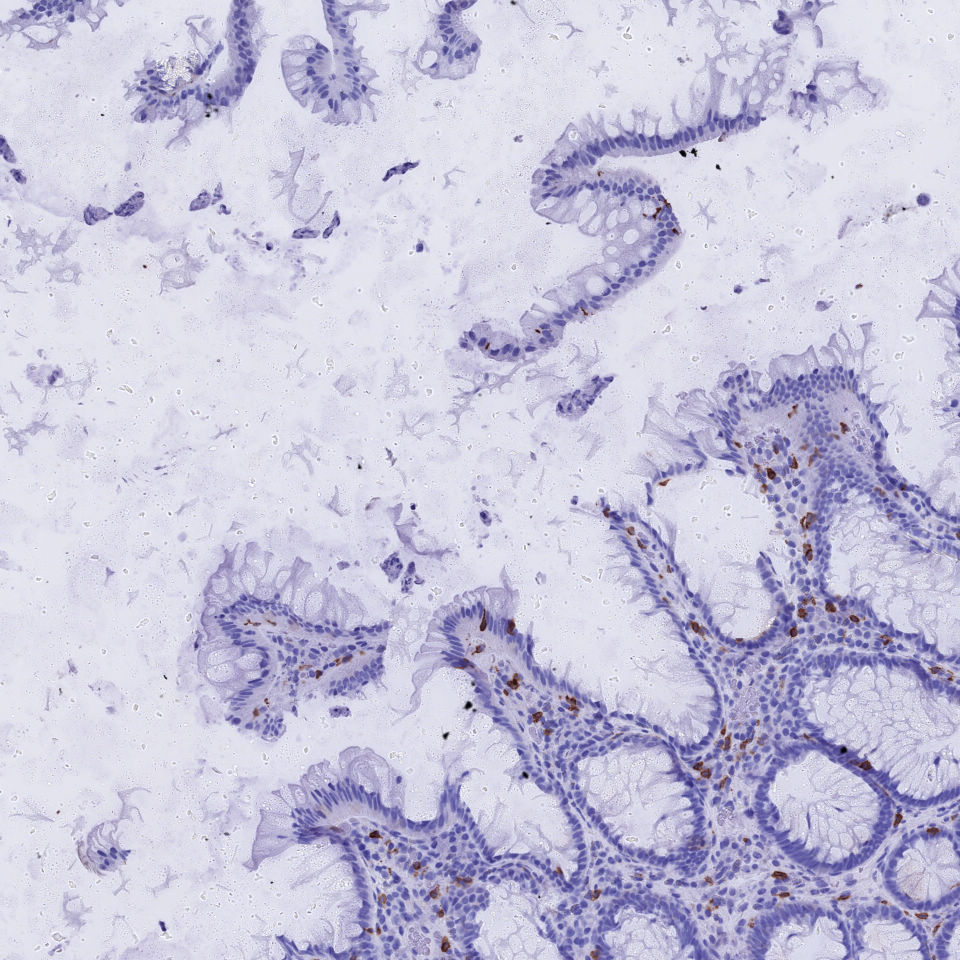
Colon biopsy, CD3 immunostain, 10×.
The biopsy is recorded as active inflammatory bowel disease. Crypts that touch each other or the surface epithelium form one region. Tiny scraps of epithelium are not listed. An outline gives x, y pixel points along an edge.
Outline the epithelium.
(0, 37) (19, 33) (31, 50) (56, 50) (59, 40) (71, 35) (70, 24) (82, 21) (96, 31) (108, 16) (109, 1) (123, 6) (131, 0) (25, 0) (29, 8) (22, 6) (0, 19)
(256, 0) (231, 1) (224, 44) (207, 38) (203, 52) (180, 59) (170, 55) (164, 62) (148, 55) (133, 81) (124, 85) (124, 100) (137, 99) (130, 112) (132, 121) (151, 126) (177, 119) (179, 125) (170, 141) (188, 144) (194, 129) (237, 106) (254, 79) (268, 38)
(320, 0) (332, 44) (329, 47) (310, 34) (293, 38) (279, 62) (284, 85) (302, 108) (309, 108) (327, 126) (358, 126) (365, 118) (377, 122) (379, 110) (371, 98) (385, 93) (372, 85) (379, 75) (362, 54) (364, 46) (355, 45) (357, 18) (353, 15) (364, 11) (376, 17) (387, 11) (389, 4) (381, 0)
(479, 0) (448, 0) (430, 19) (431, 30) (410, 63) (401, 64) (399, 84) (405, 91) (410, 87) (415, 90) (416, 82) (424, 75) (432, 80) (459, 81) (476, 71) (482, 40) (463, 16)
(830, 4) (801, 0) (795, 7) (791, 0) (779, 0) (771, 27) (781, 41) (761, 41) (752, 72) (739, 83) (717, 63) (739, 59) (748, 50) (744, 45) (736, 51) (724, 48) (709, 62) (708, 87) (689, 89) (689, 113) (681, 116) (674, 109) (669, 129) (660, 130) (662, 117) (651, 118) (637, 110) (631, 112) (628, 126) (621, 117) (609, 121) (602, 113) (595, 120) (588, 114) (579, 123) (568, 124) (530, 177) (529, 206) (550, 223) (576, 225) (583, 236) (598, 239) (600, 259) (550, 289) (544, 298) (554, 306) (547, 309) (535, 303) (519, 318) (518, 331) (497, 328) (481, 315) (461, 333) (458, 349) (489, 362) (512, 365) (515, 373) (526, 369) (525, 380) (537, 387) (539, 404) (551, 404) (558, 418) (576, 422) (586, 415) (615, 376) (593, 373) (598, 358) (579, 352) (575, 361) (582, 380) (569, 387) (568, 377) (559, 375) (554, 364) (540, 365) (539, 360) (561, 347) (568, 325) (588, 323) (653, 279) (685, 238) (661, 183) (642, 169) (613, 168) (612, 162) (669, 156) (704, 142) (724, 142) (746, 134) (767, 120) (772, 111) (770, 99) (783, 92) (787, 117) (794, 123) (806, 119) (804, 128) (811, 132) (813, 118) (822, 114) (827, 119) (830, 109) (839, 104) (820, 85) (825, 76) (833, 78) (839, 71) (830, 62) (820, 63) (799, 89) (800, 82) (789, 78) (788, 61) (799, 25) (815, 23)
(682, 2) (686, 12) (693, 1) (697, 0) (699, 2) (698, 8) (703, 16) (698, 19) (698, 28) (705, 24) (711, 26) (717, 24) (718, 21) (715, 15) (715, 10) (709, 0) (684, 0)
(959, 255) (954, 258) (949, 268) (931, 281) (932, 287) (923, 299) (917, 316) (919, 320) (924, 318) (934, 318) (938, 322) (941, 319) (946, 320) (942, 323) (942, 339) (946, 344) (944, 360) (948, 369) (938, 377) (942, 395) (938, 400) (932, 399) (929, 405) (932, 408) (932, 415) (935, 418) (941, 417) (944, 421) (938, 426) (939, 429) (944, 430) (954, 438) (954, 444) (948, 451) (948, 456) (959, 458) (959, 376) (949, 388) (944, 379) (949, 375) (959, 374)
(873, 321) (857, 325) (860, 347) (840, 327) (819, 348) (783, 353) (764, 372) (733, 360) (710, 390) (680, 392) (670, 412) (650, 396) (641, 432) (654, 437) (652, 448) (632, 465) (632, 474) (646, 479) (640, 480) (644, 494) (630, 490) (625, 499) (612, 489) (618, 496) (613, 504) (606, 493) (577, 510) (607, 526) (603, 542) (614, 550) (605, 571) (621, 587) (631, 587) (628, 602) (645, 599) (639, 604) (649, 607) (638, 610) (640, 617) (660, 614) (662, 635) (685, 648) (646, 664) (658, 674) (662, 662) (666, 677) (698, 689) (676, 716) (658, 713) (649, 702) (643, 712) (646, 700) (633, 690) (607, 700) (600, 684) (592, 690) (571, 675) (571, 661) (563, 669) (551, 658) (539, 663) (534, 623) (518, 628) (520, 592) (508, 578) (441, 605) (413, 651) (410, 629) (400, 623) (401, 604) (387, 618) (373, 616) (359, 598) (319, 579) (301, 557) (272, 571) (274, 552) (253, 541) (224, 552) (201, 591) (190, 646) (221, 717) (239, 734) (275, 744) (287, 732) (290, 706) (268, 696) (275, 664) (264, 626) (322, 640) (378, 642) (320, 683) (327, 701) (364, 701) (369, 688) (387, 692) (387, 659) (396, 656) (400, 665) (406, 660) (415, 667) (413, 691) (394, 711) (402, 720) (420, 707) (422, 688) (440, 669) (459, 674) (467, 695) (457, 715) (462, 736) (446, 750) (451, 731) (442, 734) (442, 779) (433, 780) (432, 792) (419, 800) (424, 810) (417, 819) (409, 815) (409, 781) (368, 746) (350, 746) (335, 764) (321, 761) (297, 781) (268, 791) (272, 802) (256, 809) (243, 867) (252, 873) (298, 846) (327, 856) (317, 873) (333, 867) (349, 887) (332, 894) (340, 911) (335, 925) (327, 922) (298, 941) (286, 929) (260, 935) (259, 959) (379, 959) (370, 878) (350, 839) (335, 826) (349, 817) (411, 836) (450, 826) (469, 833) (489, 865) (472, 881) (443, 889) (437, 910) (463, 959) (539, 959) (547, 944) (550, 957) (577, 959) (567, 941) (570, 897) (583, 885) (590, 853) (574, 804) (620, 853) (686, 877) (697, 873) (709, 854) (706, 813) (679, 757) (702, 751) (715, 737) (721, 694) (634, 532) (642, 530) (665, 554) (679, 588) (722, 643) (759, 650) (787, 636) (793, 607) (764, 551) (752, 563) (749, 557) (724, 562) (737, 573) (731, 584) (736, 591) (759, 592) (768, 603) (762, 629) (740, 636) (724, 627) (734, 625) (735, 612) (724, 610) (715, 581) (707, 581) (701, 567) (695, 577) (687, 561) (677, 560) (677, 523) (652, 509) (657, 488) (714, 470) (712, 459) (732, 465) (724, 470) (728, 477) (746, 479) (751, 470) (745, 445) (757, 429) (787, 433) (806, 462) (810, 502) (804, 528) (821, 596) (959, 669) (959, 638) (939, 634) (937, 601) (959, 596) (959, 544) (935, 538) (890, 494) (911, 493) (935, 517) (959, 526) (958, 495) (943, 491) (955, 477) (950, 467) (912, 482) (893, 463) (881, 415) (891, 405) (889, 415) (898, 419) (893, 433) (911, 428) (895, 409) (891, 387) (882, 400) (871, 399) (885, 385) (872, 376) (878, 366) (865, 364) (877, 338); excluding (506, 904) (509, 909) (505, 910) (504, 915) (511, 919) (515, 929) (509, 932) (505, 937) (495, 936) (493, 941) (490, 942) (488, 940) (489, 930) (483, 927) (484, 922) (478, 916) (483, 912) (487, 912) (496, 921) (499, 921) (501, 919) (499, 914) (502, 912) (502, 909); excluding (670, 787) (672, 790) (664, 810) (652, 825) (647, 840) (640, 843) (635, 836) (635, 827) (624, 819) (632, 804) (632, 797) (651, 793) (660, 785); excluding (643, 762) (643, 766) (638, 773) (637, 777) (633, 777) (632, 774) (629, 772) (627, 773) (622, 782) (622, 785) (620, 787) (616, 786) (614, 787) (611, 795) (606, 794) (604, 796) (602, 795) (604, 787) (608, 782) (614, 783) (616, 777) (620, 774) (621, 772) (620, 759) (622, 756) (625, 756) (628, 760) (630, 760) (634, 763) (640, 761); excluding (476, 720) (480, 721) (487, 716) (491, 725) (486, 733) (499, 732) (496, 741) (487, 742) (488, 752) (491, 748) (495, 749) (498, 745) (504, 744) (506, 754) (510, 751) (515, 752) (517, 760) (503, 772) (510, 778) (509, 786) (511, 788) (515, 784) (522, 790) (526, 783) (532, 783) (541, 796) (555, 802) (553, 807) (561, 820) (560, 839) (551, 839) (543, 832) (541, 826) (530, 821) (521, 827) (517, 824) (511, 826) (503, 819) (507, 805) (499, 798) (496, 799) (490, 820) (483, 809) (475, 816) (472, 808) (461, 798) (463, 785) (472, 779) (475, 770) (467, 768) (463, 762) (465, 751) (474, 745) (466, 732); excluding (475, 658) (489, 651) (504, 655) (542, 688) (604, 719) (632, 722) (654, 734) (631, 733) (602, 743) (588, 742) (568, 766) (570, 789) (566, 790) (537, 765) (529, 743) (496, 697) (485, 667); excluding (836, 538) (840, 540) (839, 544) (835, 548) (837, 552) (848, 555) (854, 549) (864, 546) (868, 551) (868, 556) (866, 558) (862, 559) (859, 563) (856, 563) (849, 569) (849, 576) (844, 583) (848, 587) (848, 590) (845, 593) (837, 592) (830, 585) (833, 581) (832, 579) (835, 576) (832, 571) (833, 566) (831, 564) (831, 560) (833, 558) (832, 541); excluding (854, 410) (858, 411) (864, 419) (864, 447) (866, 449) (865, 455) (869, 461) (868, 465) (861, 461) (854, 451) (849, 438) (847, 416)
(913, 659) (836, 651) (812, 656) (792, 673) (786, 698) (808, 737) (775, 753) (753, 810) (760, 830) (797, 864) (819, 873) (852, 870) (887, 838) (893, 799) (928, 808) (959, 796) (959, 758) (948, 750) (888, 744) (885, 725) (847, 723) (834, 712) (831, 698) (854, 699) (861, 678) (878, 694) (900, 679) (932, 722) (955, 734) (959, 688); excluding (778, 774) (786, 774) (789, 768) (800, 765) (808, 759) (815, 762) (828, 762) (836, 766) (834, 772) (837, 777) (834, 784) (838, 787) (849, 782) (851, 788) (848, 793) (833, 791) (829, 798) (831, 803) (829, 810) (821, 809) (816, 800) (794, 809) (791, 807) (793, 800) (790, 797) (782, 803) (778, 803) (770, 795)
(98, 825) (78, 845) (78, 856) (87, 870) (98, 877) (104, 877) (124, 865) (131, 851) (122, 846) (120, 838) (113, 831) (107, 832) (103, 825)
(591, 937) (591, 959) (714, 959) (682, 906) (650, 891) (611, 901)
(959, 816) (950, 828) (933, 826) (905, 836) (890, 854) (884, 887) (905, 907) (937, 911) (959, 901)
(744, 942) (746, 959) (788, 959) (795, 941) (821, 933) (834, 946) (826, 959) (888, 959) (887, 948) (872, 945) (878, 934) (870, 928) (883, 927) (906, 945) (896, 959) (931, 959) (920, 927) (895, 907) (878, 903) (858, 906) (849, 921) (815, 902) (782, 903) (751, 921)
(959, 910) (943, 925) (935, 940) (937, 959) (959, 959) (959, 952) (956, 947) (959, 935) (956, 932) (959, 931)
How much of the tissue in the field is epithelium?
About 60%.